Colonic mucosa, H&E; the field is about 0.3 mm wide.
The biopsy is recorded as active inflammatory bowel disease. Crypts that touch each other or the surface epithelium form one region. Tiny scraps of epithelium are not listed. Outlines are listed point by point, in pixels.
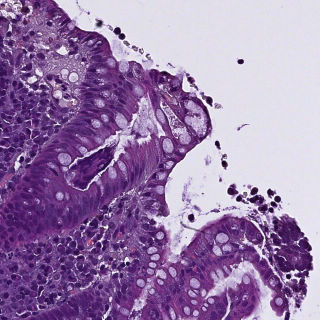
Epithelium:
27,0 79,46 88,64 72,121 0,212 0,244 10,248 71,229 128,190 138,199 125,270 54,309 18,319 247,319 263,287 271,307 286,310 282,275 296,271 303,280 313,267 312,247 295,220 275,218 264,237 250,221 226,215 174,254 164,226 150,218 168,214 171,173 212,133 203,102 175,75 119,61 104,36 79,27 55,1
Epithelium makes up about 60% of the tissue, in 1 region, 1 cut by the border.